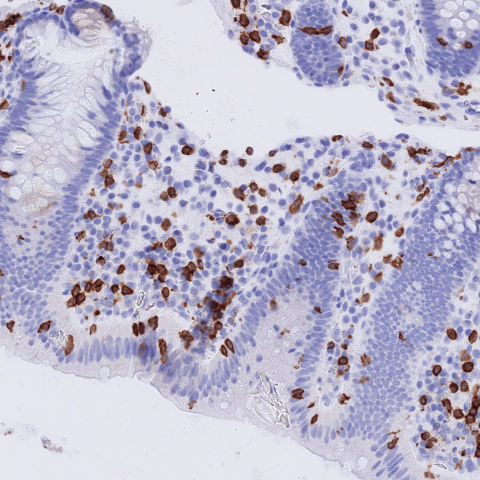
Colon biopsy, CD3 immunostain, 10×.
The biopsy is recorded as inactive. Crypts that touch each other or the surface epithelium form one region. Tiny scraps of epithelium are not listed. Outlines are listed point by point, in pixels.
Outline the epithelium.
25,18 10,52 17,94 0,125 0,346 86,379 136,376 186,412 247,418 258,427 264,423 251,397 264,386 300,445 342,469 351,461 359,479 455,479 418,464 404,427 420,358 447,333 479,264 479,146 454,159 373,300 350,390 338,409 323,410 317,386 346,236 364,209 369,183 362,174 374,161 355,160 329,181 234,334 210,358 180,351 154,331 93,335 65,313 58,284 83,199 114,148 123,98 153,41 137,20 95,0; excluding 35,50 36,47 40,44 36,36 45,35 47,33 47,27 49,24 51,24 57,29 57,43 59,46 66,47 69,44 72,49 76,50 83,48 93,49 105,44 108,39 112,40 113,45 112,47 108,48 100,57 101,62 98,65 93,63 91,66 86,67 86,76 82,79 79,76 77,78 78,81 76,83 73,81 69,81 69,79 73,76 73,72 68,67 66,68 62,62 59,63 53,60 46,59 40,54 39,51
308,0 295,13 291,54 308,81 319,88 334,88 346,71 345,55 335,39 336,19 326,0
417,0 428,74 446,82 472,77 479,68 479,0
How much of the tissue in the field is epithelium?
About 50%.